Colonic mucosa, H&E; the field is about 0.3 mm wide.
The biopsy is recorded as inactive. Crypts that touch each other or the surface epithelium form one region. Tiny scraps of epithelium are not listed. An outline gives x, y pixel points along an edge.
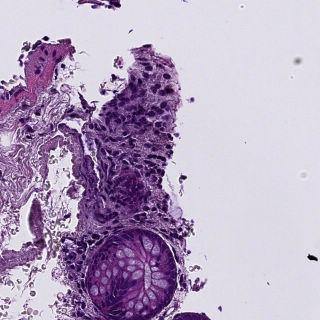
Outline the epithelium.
129,228 110,237 89,259 85,289 108,319 152,319 174,296 176,261 159,235
114,175 110,183 110,193 115,202 126,208 142,206 147,200 147,190 144,184 131,171 121,171
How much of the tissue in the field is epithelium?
About 15%.